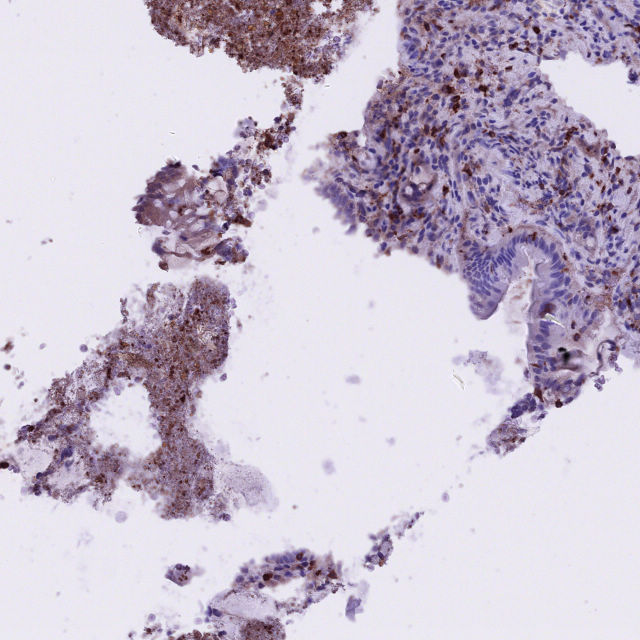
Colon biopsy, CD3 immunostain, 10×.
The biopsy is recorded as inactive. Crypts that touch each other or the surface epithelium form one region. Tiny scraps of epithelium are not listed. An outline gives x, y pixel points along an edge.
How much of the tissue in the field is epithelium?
About 10%.
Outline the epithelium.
167,160 145,188 135,216 143,227 173,232 178,246 174,262 183,264 189,245 204,243 215,233 230,201 213,179 197,180 182,162
461,231 459,277 467,286 472,313 482,320 490,318 510,285 530,271 528,365 540,388 572,397 588,379 585,353 606,320 606,297 579,281 562,245 541,229 523,231 495,244 481,243
311,551 307,547 287,549 278,554 268,555 265,561 269,564 291,564 307,559